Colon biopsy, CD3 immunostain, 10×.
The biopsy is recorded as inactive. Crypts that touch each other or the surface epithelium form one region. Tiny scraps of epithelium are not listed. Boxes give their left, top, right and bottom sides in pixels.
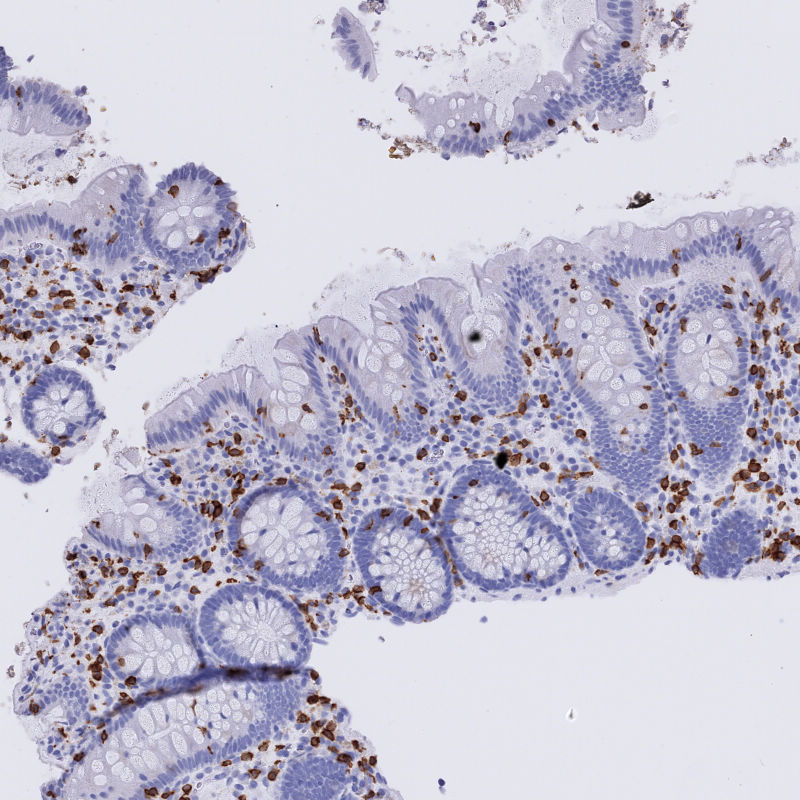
Epithelium:
left=0, top=46, right=92, bottom=138
left=332, top=8, right=379, bottom=81
left=410, top=0, right=650, bottom=158
left=0, top=162, right=241, bottom=277
left=142, top=205, right=799, bottom=497
left=21, top=366, right=101, bottom=446
left=0, top=445, right=52, bottom=485
left=82, top=472, right=203, bottom=565
left=227, top=479, right=347, bottom=592
left=354, top=464, right=573, bottom=622
left=571, top=487, right=646, bottom=572
left=695, top=508, right=761, bottom=577
left=39, top=581, right=313, bottom=799
left=18, top=671, right=95, bottom=727
left=278, top=754, right=350, bottom=799
Epithelium makes up about 60% of the tissue, in 15 regions, 7 cut by the border.